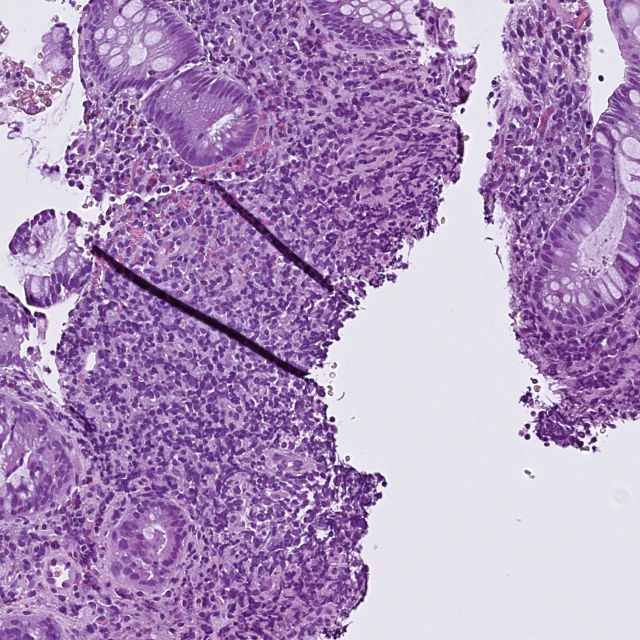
Colon biopsy, H&E, 10×.
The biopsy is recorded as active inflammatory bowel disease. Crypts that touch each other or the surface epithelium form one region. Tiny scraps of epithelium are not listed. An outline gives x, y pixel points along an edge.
Epithelium makes up about 20% of the tissue, in 9 regions, 6 cut by the border.
Epithelium:
41,39 44,73 68,79 76,54 81,71 103,89 132,92 147,120 192,165 220,166 255,137 261,121 254,98 202,62 194,33 160,0 90,0 77,48 62,24
303,0 331,34 367,53 405,45 415,36 403,10 413,0
639,0 603,0 624,81 594,129 590,184 549,233 533,276 537,309 570,335 622,305 639,278; excluding 626,200 625,224 614,259 599,275 589,274 581,265 581,244 599,227 616,200
53,209 47,209 37,213 30,220 25,221 16,230 8,245 10,252 14,256 21,255 26,258 37,258 54,242 59,230 57,227 56,212
74,212 66,214 68,225 64,238 67,246 54,260 49,272 31,273 25,279 25,299 34,307 45,309 56,305 86,284 92,265 84,256 84,249 76,241 76,231 83,227 85,222
0,302 0,368 19,366 25,362 20,350 29,337 31,319
0,395 0,521 41,512 69,491 75,475 66,442 35,408
146,495 130,500 125,520 112,535 109,569 118,581 153,591 161,589 173,574 189,531 181,509 166,499
64,635 49,616 33,614 0,619 0,639 64,639